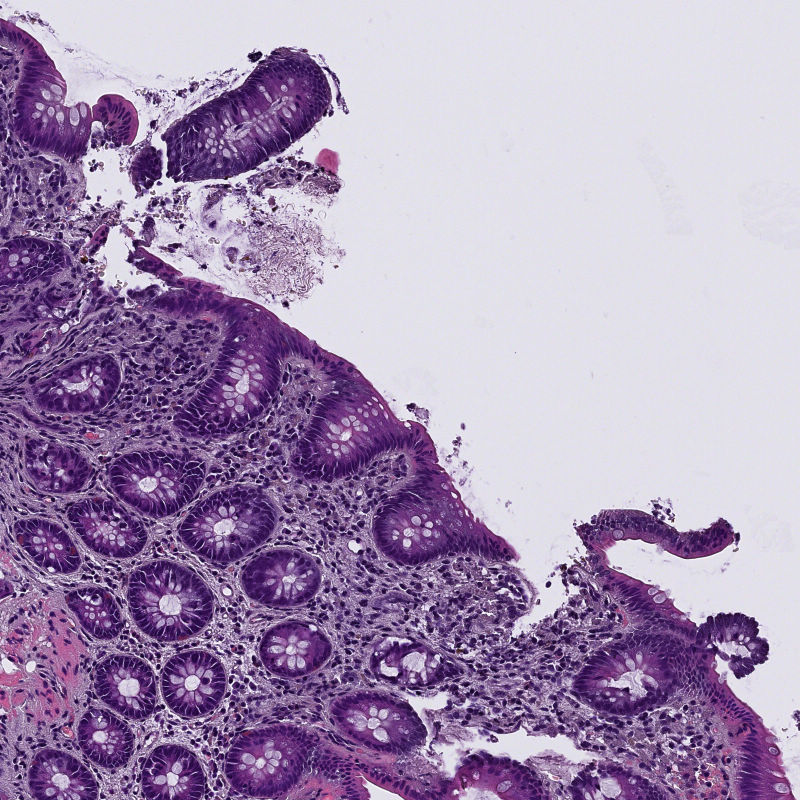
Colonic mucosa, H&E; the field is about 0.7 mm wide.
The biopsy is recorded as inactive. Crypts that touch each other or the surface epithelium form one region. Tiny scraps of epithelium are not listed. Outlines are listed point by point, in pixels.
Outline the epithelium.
(0, 18) (0, 45) (21, 59) (12, 120) (20, 140) (44, 153) (74, 160) (87, 152) (91, 123) (99, 121) (115, 145) (133, 142) (140, 123) (130, 101) (106, 94) (93, 105) (68, 105) (67, 84) (42, 45) (12, 21)
(321, 67) (302, 54) (274, 53) (239, 88) (196, 109) (164, 134) (166, 176) (190, 182) (226, 179) (291, 147) (331, 103) (332, 90)
(17, 237) (0, 247) (0, 291) (38, 288) (0, 326) (35, 325) (23, 336) (19, 350) (22, 358) (32, 360) (58, 346) (69, 328) (83, 322) (92, 309) (124, 298) (110, 287) (104, 292) (100, 280) (61, 245) (36, 237)
(146, 217) (142, 225) (145, 240) (133, 241) (135, 249) (130, 259) (164, 287) (152, 285) (134, 291) (132, 296) (147, 310) (168, 317) (212, 318) (223, 336) (210, 377) (177, 410) (172, 423) (177, 432) (200, 441) (220, 441) (240, 433) (275, 399) (285, 365) (302, 363) (316, 376) (318, 394) (310, 422) (291, 455) (295, 475) (313, 483) (331, 483) (358, 473) (377, 458) (405, 455) (410, 463) (409, 475) (385, 501) (373, 524) (373, 539) (384, 555) (408, 566) (452, 557) (473, 557) (501, 565) (517, 558) (505, 538) (467, 509) (422, 425) (400, 420) (353, 364) (264, 307) (229, 296) (210, 283) (183, 277) (147, 251) (156, 236) (153, 219)
(153, 146) (146, 147) (131, 167) (132, 180) (137, 190) (141, 192) (150, 189) (162, 175) (162, 151)
(120, 368) (107, 354) (88, 356) (37, 382) (32, 397) (37, 406) (52, 413) (92, 413) (103, 408) (117, 391)
(26, 444) (26, 472) (42, 490) (66, 495) (79, 491) (87, 483) (92, 469) (89, 461) (76, 450) (41, 438)
(70, 510) (68, 519) (85, 545) (99, 556) (124, 560) (136, 556) (147, 544) (148, 534) (143, 524) (110, 499) (86, 498)
(119, 458) (109, 472) (113, 490) (138, 512) (157, 519) (185, 507) (206, 476) (205, 464) (195, 454) (139, 449)
(260, 488) (236, 486) (200, 502) (179, 527) (184, 544) (216, 565) (237, 561) (272, 535) (279, 512) (273, 499)
(582, 525) (578, 533) (590, 575) (618, 602) (631, 628) (586, 661) (575, 679) (577, 695) (603, 714) (630, 716) (663, 706) (684, 691) (727, 731) (735, 749) (738, 799) (796, 799) (776, 738) (717, 670) (718, 661) (725, 661) (739, 678) (766, 659) (769, 647) (756, 621) (720, 613) (698, 624) (657, 586) (613, 567) (607, 554) (619, 541) (640, 540) (684, 559) (704, 558) (737, 538) (731, 525) (720, 520) (680, 531) (629, 509) (606, 511)
(14, 526) (19, 545) (37, 566) (51, 574) (70, 574) (78, 569) (80, 553) (59, 525) (42, 518) (30, 518)
(72, 591) (66, 597) (66, 604) (86, 632) (102, 641) (114, 639) (124, 626) (121, 610) (104, 589) (84, 586)
(135, 570) (127, 584) (127, 599) (134, 622) (145, 634) (163, 643) (195, 637) (210, 623) (215, 599) (195, 573) (168, 560)
(245, 568) (241, 582) (246, 594) (268, 607) (301, 605) (317, 593) (322, 581) (314, 560) (298, 550) (270, 551)
(302, 620) (276, 625) (264, 635) (260, 644) (260, 654) (266, 667) (286, 679) (313, 673) (330, 656) (332, 647) (328, 637)
(34, 758) (28, 786) (35, 799) (97, 799) (98, 783) (74, 756) (46, 749)
(91, 708) (77, 727) (78, 743) (82, 751) (92, 762) (104, 769) (115, 770) (126, 766) (135, 750) (136, 739) (133, 731) (108, 711) (97, 707)
(110, 656) (96, 668) (94, 688) (105, 705) (128, 719) (148, 718) (157, 706) (158, 691) (152, 670) (137, 657)
(150, 754) (141, 772) (141, 789) (146, 799) (201, 799) (207, 780) (194, 753) (178, 744) (164, 744)
(189, 650) (168, 661) (161, 673) (161, 688) (174, 713) (197, 719) (220, 705) (228, 679) (217, 657) (204, 650)
(224, 768) (237, 791) (261, 799) (282, 798) (302, 782) (321, 787) (329, 799) (371, 799) (368, 783) (403, 799) (460, 799) (468, 790) (491, 792) (500, 799) (550, 799) (539, 775) (508, 756) (479, 752) (452, 775) (432, 766) (373, 766) (314, 730) (289, 723) (245, 732) (233, 743)
(331, 707) (331, 717) (339, 731) (377, 754) (406, 756) (420, 748) (427, 736) (413, 707) (381, 690) (353, 692)
(370, 659) (377, 678) (403, 689) (432, 688) (462, 669) (453, 658) (423, 642) (388, 643)
(569, 787) (572, 799) (672, 799) (665, 787) (615, 763) (586, 767)
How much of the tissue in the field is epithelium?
About 45%.